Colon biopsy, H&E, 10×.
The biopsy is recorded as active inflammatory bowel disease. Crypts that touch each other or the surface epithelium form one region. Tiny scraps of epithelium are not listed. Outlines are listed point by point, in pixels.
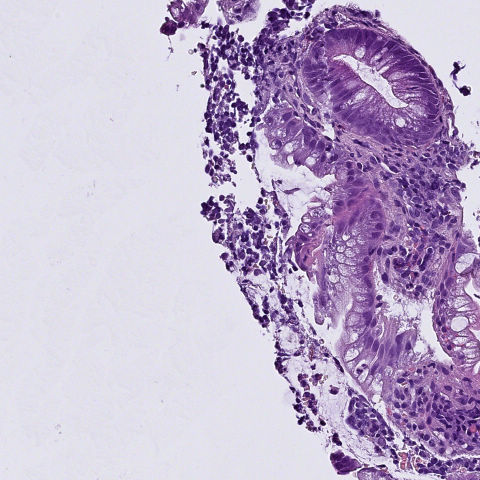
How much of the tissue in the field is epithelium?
About 35%.
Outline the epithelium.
210,0 192,0 187,3 182,0 172,1 166,7 169,15 164,18 159,29 160,33 170,37 179,29 185,30 197,26 199,18
216,0 216,4 225,20 233,25 254,16 256,12 257,0
273,108 264,118 263,129 275,160 303,166 319,178 333,176 328,185 332,214 312,208 289,244 299,267 318,281 318,302 324,308 351,299 337,352 365,394 388,397 396,387 395,374 417,338 413,331 401,331 399,323 377,314 374,266 387,225 383,207 346,152 288,108
302,62 304,82 349,129 407,149 432,140 441,122 441,98 432,73 412,48 357,27 331,30; excluding 359,73 366,69 368,69 372,74 377,73 389,84 391,92 395,98 400,102 404,103 405,105 403,107 393,106 375,87 366,82 360,76
462,230 453,235 454,246 433,283 432,323 440,345 464,380 479,384 479,341 471,323 479,315 479,306 466,291 469,283 476,285 479,281 479,248 472,235
331,456 334,467 341,475 356,471 358,479 399,479 389,472 387,466 358,464 355,460 345,456 341,452 334,453